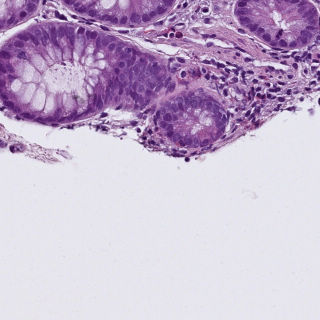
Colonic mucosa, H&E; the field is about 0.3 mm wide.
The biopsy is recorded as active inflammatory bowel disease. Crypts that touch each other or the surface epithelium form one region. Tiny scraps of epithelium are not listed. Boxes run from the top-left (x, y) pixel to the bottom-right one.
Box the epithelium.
(0, 22) to (169, 126)
(0, 0) to (40, 31)
(61, 0) to (176, 28)
(156, 90) to (227, 150)
(235, 0) to (319, 50)
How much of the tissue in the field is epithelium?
About 50%.